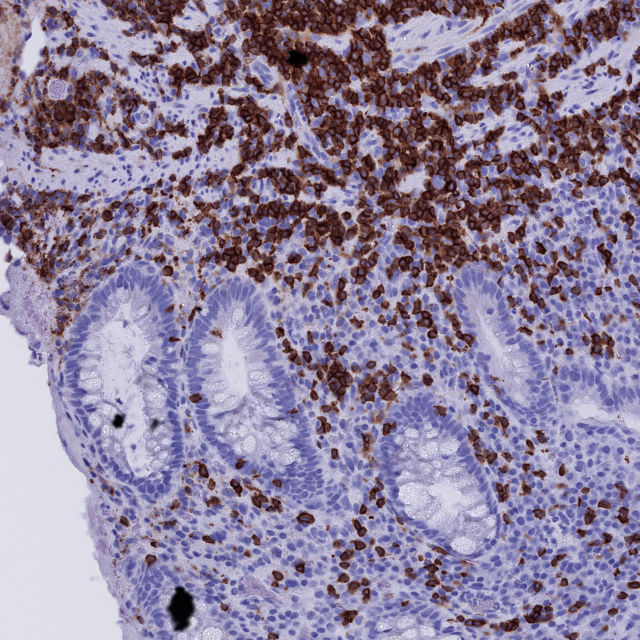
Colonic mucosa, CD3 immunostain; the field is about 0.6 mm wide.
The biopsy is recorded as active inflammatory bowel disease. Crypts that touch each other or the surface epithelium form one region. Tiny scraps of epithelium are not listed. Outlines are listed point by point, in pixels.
Epithelium:
128,266 75,316 65,348 66,394 111,474 163,501 184,463 181,316 162,278; excluding 113,323 120,323 126,328 137,327 146,344 146,350 134,374 145,425 143,434 136,440 131,439 136,428 131,420 131,403 106,390 103,372 106,361 106,350 103,345 104,331
228,278 205,298 184,363 202,435 234,470 294,503 342,511 347,489 329,472 296,398 271,298 250,280; excluding 230,333 235,335 237,345 243,353 246,364 247,392 244,395 239,395 228,389 228,382 224,374 224,345
464,267 451,287 455,312 482,379 517,420 547,425 558,415 553,383 562,409 578,429 617,439 639,460 639,431 625,422 639,421 639,379 609,381 585,363 563,365 552,380 500,284 479,264
392,401 379,462 398,516 440,553 459,560 493,553 502,518 463,424 427,393
122,564 126,591 155,639 256,639 160,555 132,556
365,624 366,639 470,639 436,606 405,596 378,602
Epithelium makes up about 20% of the tissue, in 6 regions, 3 cut by the border.